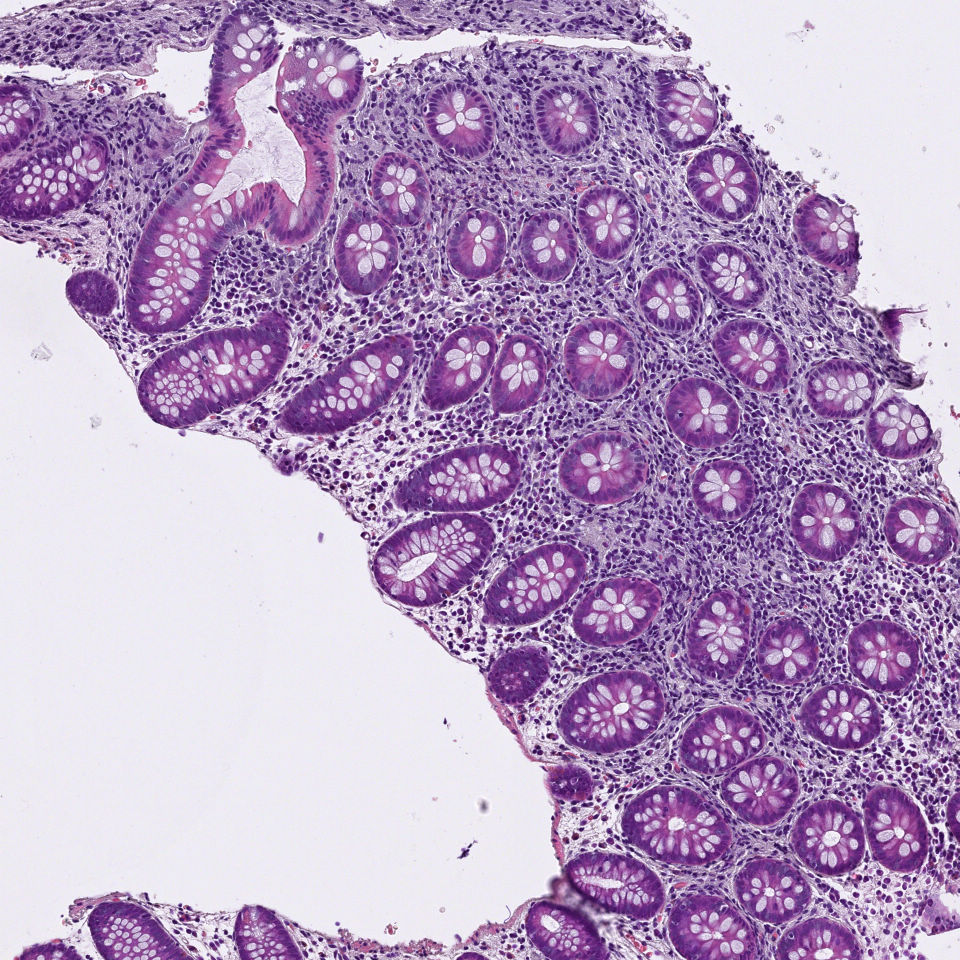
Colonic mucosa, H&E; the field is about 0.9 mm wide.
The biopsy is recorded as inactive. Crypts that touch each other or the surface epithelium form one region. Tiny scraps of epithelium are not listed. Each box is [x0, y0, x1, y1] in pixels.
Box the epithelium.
[0, 84, 45, 162]
[126, 0, 366, 335]
[425, 80, 497, 161]
[534, 84, 601, 157]
[653, 69, 720, 151]
[0, 132, 112, 221]
[335, 153, 430, 295]
[447, 211, 507, 279]
[520, 211, 578, 282]
[577, 186, 639, 261]
[687, 146, 759, 222]
[697, 243, 767, 309]
[794, 194, 862, 272]
[66, 270, 118, 317]
[137, 312, 291, 429]
[281, 336, 414, 436]
[424, 326, 548, 414]
[565, 319, 638, 400]
[639, 267, 703, 334]
[665, 379, 740, 448]
[714, 319, 792, 393]
[806, 358, 935, 460]
[881, 309, 902, 344]
[371, 444, 522, 608]
[560, 432, 648, 505]
[692, 461, 756, 521]
[791, 483, 862, 562]
[885, 497, 958, 565]
[484, 543, 587, 627]
[573, 578, 661, 647]
[687, 591, 752, 681]
[757, 618, 819, 685]
[848, 621, 921, 693]
[489, 647, 550, 706]
[547, 765, 594, 801]
[559, 671, 665, 755]
[680, 707, 800, 826]
[800, 683, 882, 750]
[563, 851, 666, 920]
[622, 786, 732, 867]
[735, 858, 812, 924]
[792, 787, 930, 877]
[947, 792, 959, 843]
[17, 941, 83, 959]
[88, 900, 195, 959]
[233, 905, 303, 959]
[525, 899, 610, 959]
[669, 896, 758, 959]
[777, 918, 863, 959]
[919, 896, 959, 935]
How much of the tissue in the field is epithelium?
About 40%.